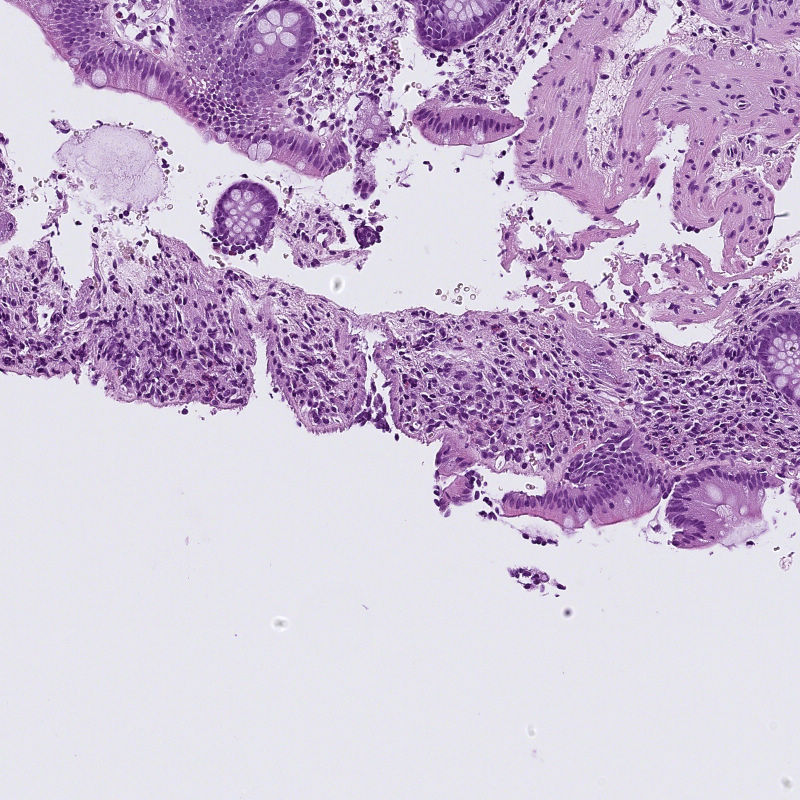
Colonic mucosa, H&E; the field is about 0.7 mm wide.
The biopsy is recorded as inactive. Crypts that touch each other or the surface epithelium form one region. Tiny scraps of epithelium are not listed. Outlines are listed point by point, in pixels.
Epithelium makes up about 20% of the tissue, in 8 regions, 3 cut by the border.
Epithelium:
7,0 37,23 84,83 163,103 206,139 226,143 251,161 273,161 321,180 351,161 352,146 366,152 389,134 391,115 366,91 358,97 353,124 330,138 288,122 293,75 316,32 298,2 267,5 235,34 233,22 255,0 176,0 181,71 118,40 109,0
405,0 414,11 418,40 438,52 452,50 476,38 514,0
411,115 421,135 439,146 485,145 514,135 523,127 517,116 506,111 446,107 433,100 420,105
262,184 244,180 221,196 213,210 213,226 205,234 214,251 236,256 265,244 279,205
363,222 354,230 354,236 359,247 365,249 379,243 381,240 380,232 376,228 368,226
781,312 760,332 757,358 769,383 799,409 799,313
450,434 444,437 435,457 436,476 450,481 439,491 434,502 443,513 451,505 460,506 468,502 478,478 473,456
497,503 508,517 540,518 574,531 587,522 597,527 634,520 667,500 666,517 675,530 672,545 694,550 719,542 729,521 759,519 766,490 782,494 785,483 771,473 734,463 684,475 669,473 649,454 635,428 623,422 588,443 559,479 545,485 543,493 510,491